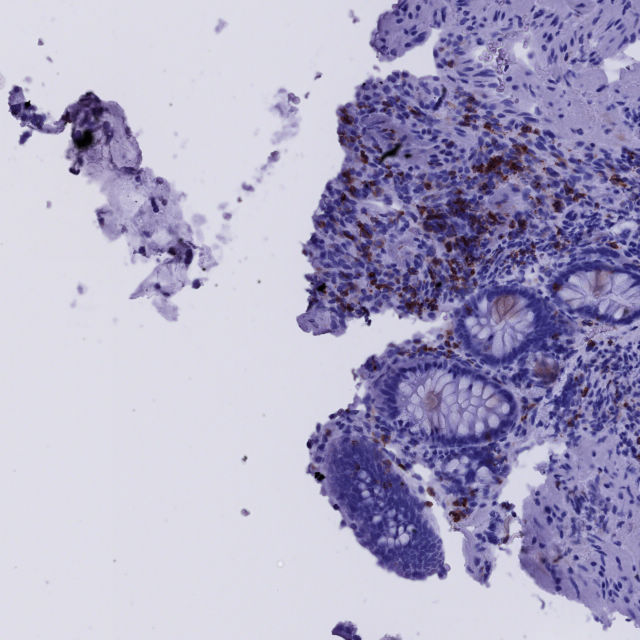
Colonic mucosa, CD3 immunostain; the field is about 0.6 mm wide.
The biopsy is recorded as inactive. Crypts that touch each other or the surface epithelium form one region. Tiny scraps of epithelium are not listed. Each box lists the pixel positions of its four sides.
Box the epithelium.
left=374, top=359, right=518, bottom=499
left=454, top=285, right=569, bottom=367
left=550, top=261, right=639, bottom=327
left=326, top=437, right=445, bottom=581
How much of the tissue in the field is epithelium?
About 15%.